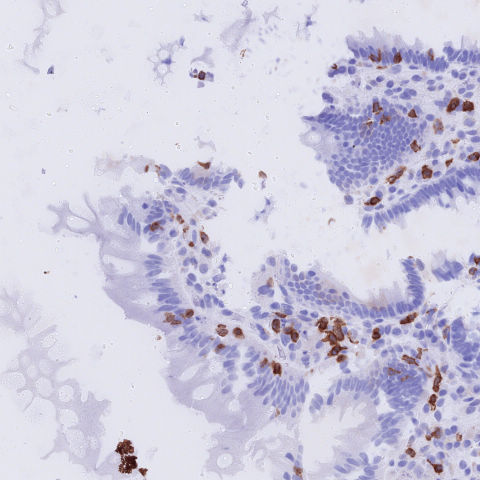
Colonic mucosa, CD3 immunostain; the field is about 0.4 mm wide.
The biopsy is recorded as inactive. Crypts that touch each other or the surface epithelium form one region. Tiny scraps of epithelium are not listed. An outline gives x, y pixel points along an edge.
Epithelium:
429,125 404,106 375,98 304,116 301,140 326,166 330,182 350,196 407,165 423,149
345,40 347,50 352,54 352,64 382,69 405,67 433,74 445,73 455,66 479,67 479,45 466,36 461,38 458,48 451,41 445,43 439,55 432,47 426,47 418,40 407,44 398,34 389,35 378,30 370,37 364,34 350,35
100,158 95,167 103,173 120,175 131,166 141,173 154,172 165,186 155,196 147,191 135,197 126,184 120,197 103,196 96,208 87,194 83,197 87,226 75,232 92,235 98,243 107,296 128,318 161,333 163,357 169,361 165,381 179,404 243,439 270,423 285,424 292,437 279,434 268,440 280,442 269,450 272,478 306,479 298,424 310,392 308,377 286,370 265,346 241,332 234,340 212,333 207,319 189,303 173,268 173,228 181,222 190,195 225,194 232,181 241,189 241,173 208,163 172,171 140,155
266,259 283,301 344,320 381,322 415,314 426,304 425,265 412,255 400,261 405,283 402,289 395,282 365,299 323,271 319,262 299,270 285,254 272,254
479,160 473,164 453,168 440,179 425,184 416,192 379,210 364,214 360,224 364,233 368,234 372,225 380,234 390,223 404,227 405,216 425,205 456,207 458,197 462,197 467,204 471,201 479,203
430,272 438,282 459,280 465,274 473,276 479,270 479,254 472,252 465,261 448,257 443,251 439,251
417,367 390,359 338,377 326,395 313,394 307,408 313,423 337,409 340,420 348,408 363,417 336,437 341,443 321,464 320,479 385,479 406,445 404,429 427,394 428,380
459,315 448,327 447,336 463,366 479,375 479,323 466,323 465,317
Epithelium makes up about 55% of the tissue, in 8 regions, 6 cut by the border.